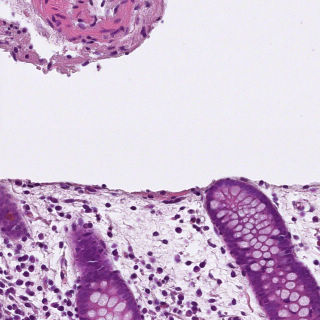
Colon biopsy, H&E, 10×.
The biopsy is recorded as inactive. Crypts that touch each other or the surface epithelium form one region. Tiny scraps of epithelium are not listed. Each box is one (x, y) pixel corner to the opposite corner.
Epithelium:
(0, 186) to (27, 240)
(69, 221) to (144, 319)
(204, 178) to (319, 319)
Epithelium makes up about 25% of the tissue, in 3 regions, 3 cut by the border.